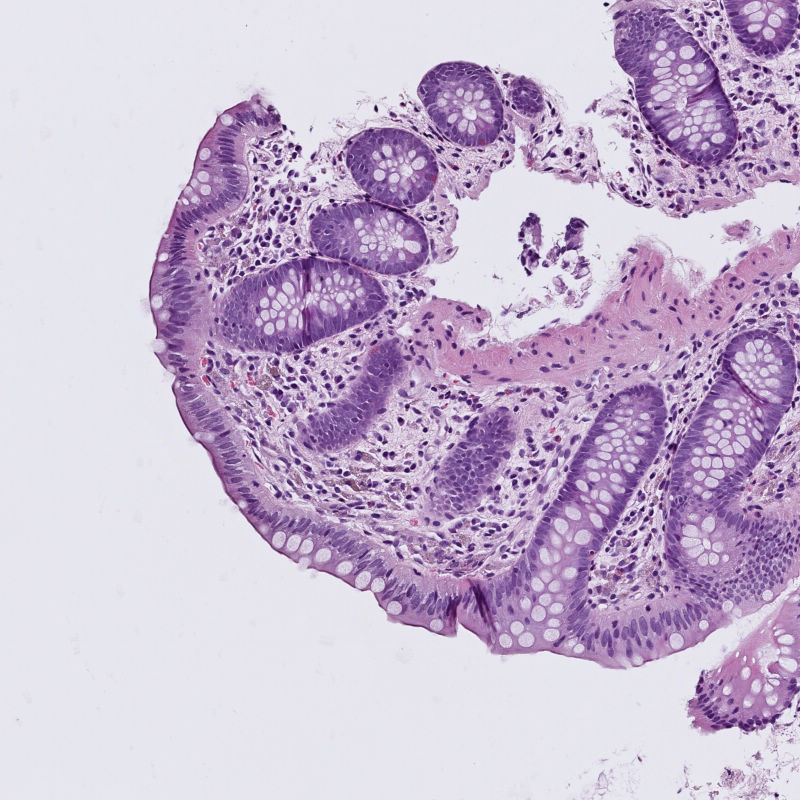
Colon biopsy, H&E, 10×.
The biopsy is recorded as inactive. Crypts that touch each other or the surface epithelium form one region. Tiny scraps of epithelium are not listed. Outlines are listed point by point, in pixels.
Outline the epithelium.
222,113 198,147 159,243 149,307 160,344 156,355 173,377 182,420 256,532 294,562 370,591 392,621 446,637 461,626 504,656 550,652 615,670 637,668 778,602 735,655 699,678 688,704 695,726 708,734 734,727 749,733 775,723 799,692 799,510 750,511 743,493 792,401 797,365 788,343 772,330 754,329 722,353 672,461 664,536 672,590 665,599 608,613 595,609 588,593 591,565 666,434 664,395 646,381 626,386 599,412 526,552 509,569 489,578 422,577 357,530 270,495 239,431 202,382 200,349 209,339 244,352 290,355 380,313 388,299 373,275 415,271 428,256 427,234 406,209 434,189 437,159 403,129 360,133 346,165 365,198 325,209 310,225 310,238 326,259 295,258 249,275 212,308 198,242 247,197 247,144 281,124 276,109 259,97
432,69 418,93 440,132 465,148 493,143 501,133 505,114 500,87 492,74 476,64 441,64
520,77 512,85 513,101 524,115 531,118 537,117 543,111 545,105 542,91 538,85 528,78
630,4 618,14 614,49 641,115 683,160 700,167 721,163 735,147 739,123 718,67 667,10 649,1
723,0 736,38 750,55 772,60 783,54 794,39 799,0
530,211 519,225 517,241 522,248 520,261 523,266 536,268 541,261 541,256 536,250 543,242 543,225 541,218 535,212
580,218 573,218 570,220 565,230 564,238 566,244 563,246 555,246 548,255 549,259 555,262 561,255 566,252 575,251 580,248 581,234 586,225 585,222
396,339 381,342 365,356 357,380 338,402 299,423 297,442 315,456 331,454 366,437 408,371 409,358
505,407 473,421 444,460 425,501 435,518 449,521 467,514 503,473 518,436 516,421
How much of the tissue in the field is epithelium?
About 50%.